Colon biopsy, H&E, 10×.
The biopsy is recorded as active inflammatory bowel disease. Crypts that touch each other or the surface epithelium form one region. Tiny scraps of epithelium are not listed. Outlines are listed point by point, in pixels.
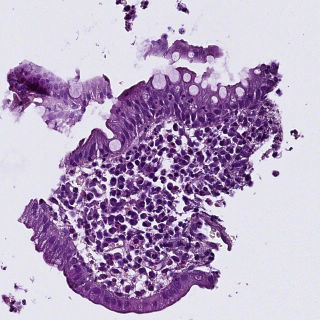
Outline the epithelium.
6,76 9,89 24,100 44,100 63,106 88,106 92,102 101,105 114,96 111,81 105,75 72,84 37,64 22,62
278,69 273,64 264,64 250,69 234,84 218,82 213,85 207,82 210,75 208,72 198,75 194,70 177,66 176,63 183,59 189,63 205,64 220,55 217,47 195,46 181,40 173,43 159,40 151,48 151,53 167,59 173,66 176,77 156,73 148,80 127,89 118,98 105,121 105,127 112,135 109,137 101,128 95,129 87,139 80,142 67,160 71,164 109,161 123,154 139,134 165,120 182,122 194,128 215,124 227,115 254,107 263,101 279,82
19,219 33,232 35,246 45,261 64,275 68,286 78,295 109,311 137,315 159,312 185,297 193,286 209,289 217,281 215,276 208,272 187,270 177,274 166,287 149,296 123,296 110,291 94,279 75,244 50,220 36,199 29,202
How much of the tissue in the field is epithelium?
About 35%.